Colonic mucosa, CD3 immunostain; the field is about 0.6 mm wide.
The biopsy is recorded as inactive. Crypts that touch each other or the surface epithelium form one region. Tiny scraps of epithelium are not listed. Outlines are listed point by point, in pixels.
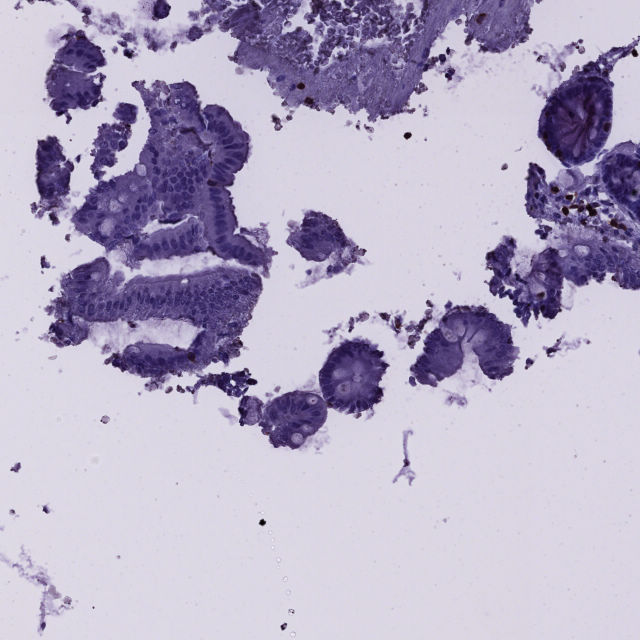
Epithelium:
81,29 72,29 63,35 64,43 48,72 47,89 57,115 66,113 69,108 94,106 102,99 104,76 97,71 103,64 103,56
134,81 150,118 132,170 104,180 138,118 136,106 119,104 116,120 99,126 90,169 101,181 74,216 79,231 132,269 205,253 253,268 270,264 271,250 233,233 238,222 225,188 249,158 249,136 223,107 202,106 187,81
593,76 560,89 541,112 538,136 550,152 573,164 590,162 611,130 613,88
49,137 38,143 36,182 42,197 56,205 68,190 73,166 62,154 57,140
287,240 308,260 325,259 342,251 347,245 347,239 337,222 314,211 305,215 301,227 296,227
639,243 585,227 563,227 520,274 510,263 517,242 508,236 485,257 492,269 490,287 510,299 523,323 532,316 553,319 561,310 567,282 581,287 610,275 622,288 639,290
610,154 602,162 604,186 608,194 639,222 639,159 629,154
48,309 54,314 50,333 59,346 80,343 97,324 190,326 195,333 186,347 140,341 105,361 123,372 160,381 167,375 201,370 211,362 226,365 238,356 243,346 240,335 251,319 262,281 244,268 225,264 192,273 127,279 122,270 114,270 105,258 98,258 71,273 63,284 64,295
388,363 371,344 351,340 326,360 319,374 320,392 297,390 264,402 247,393 258,382 247,368 199,375 189,391 194,394 201,386 211,385 238,398 238,421 258,426 276,447 298,449 324,424 328,407 358,415 378,404 383,397 380,382
511,334 504,324 482,308 467,307 450,312 426,338 423,351 411,368 413,379 434,386 455,374 469,354 476,357 487,376 502,378 510,372 517,355
Epithelium makes up about 50% of the tissue, in 10 regions, 2 cut by the border.